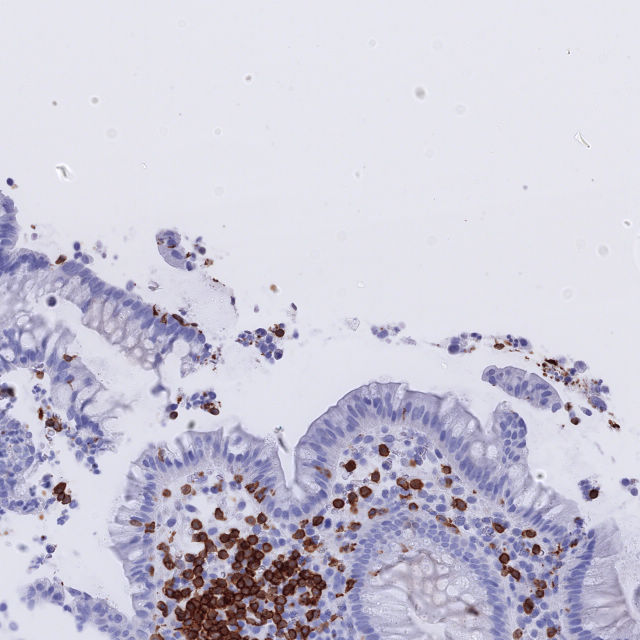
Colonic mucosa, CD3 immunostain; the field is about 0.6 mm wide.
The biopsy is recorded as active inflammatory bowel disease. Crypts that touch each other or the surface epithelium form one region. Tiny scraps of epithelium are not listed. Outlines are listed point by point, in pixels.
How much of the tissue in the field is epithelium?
About 50%.
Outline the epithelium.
0,189 0,377 19,368 43,368 57,406 88,434 89,453 113,451 120,435 106,423 121,403 96,409 106,387 71,350 75,333 62,321 50,326 30,302 43,299 50,308 70,303 79,310 83,326 158,375 178,345 186,348 179,367 183,377 210,362 213,346 202,330 109,283 84,264 18,247 18,209
160,231 155,237 160,256 170,267 176,270 185,270 189,266 190,256 181,244 181,235 175,229
639,639 639,585 629,600 617,570 622,550 620,529 603,522 590,525 573,501 534,481 524,418 509,406 498,407 485,426 449,393 411,389 393,380 351,390 316,418 293,449 293,477 288,482 280,445 241,425 226,435 221,427 189,428 174,439 175,449 166,441 150,443 130,466 123,502 108,531 110,548 132,590 131,616 105,597 47,577 29,584 21,597 30,610 42,604 59,607 73,617 80,632 90,625 109,639 154,639 158,584 152,531 173,484 201,470 222,469 276,522 301,521 328,501 337,463 353,438 381,428 407,428 425,434 481,498 562,553 572,555 561,586 564,625 570,639
482,375 486,383 510,397 527,402 537,410 548,410 554,414 563,407 555,388 535,373 512,366 492,366
0,405 0,505 19,512 35,511 39,507 35,499 16,494 32,467 35,449 24,424
367,525 347,559 345,588 361,639 512,639 507,589 471,537 405,511